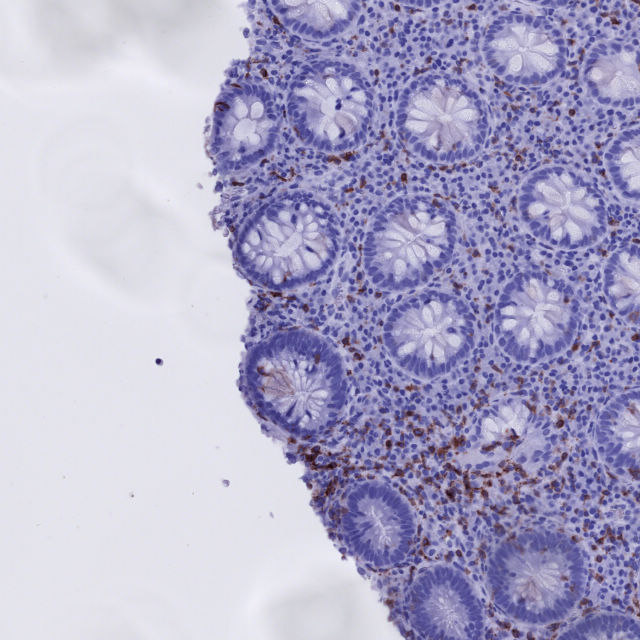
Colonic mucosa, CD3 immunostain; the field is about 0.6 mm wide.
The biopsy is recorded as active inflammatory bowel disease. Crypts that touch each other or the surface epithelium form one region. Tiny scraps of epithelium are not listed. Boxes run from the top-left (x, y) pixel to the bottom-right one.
Epithelium:
(208, 82) to (282, 173)
(271, 0) to (361, 39)
(287, 59) to (376, 152)
(396, 73) to (490, 162)
(481, 11) to (568, 87)
(584, 40) to (639, 108)
(235, 191) to (340, 291)
(363, 195) to (461, 291)
(519, 166) to (609, 249)
(604, 246) to (639, 325)
(606, 128) to (639, 201)
(243, 328) to (348, 441)
(383, 289) to (475, 378)
(495, 270) to (581, 361)
(340, 482) to (416, 566)
(451, 395) to (559, 470)
(595, 391) to (639, 481)
(408, 565) to (485, 639)
(486, 527) to (587, 625)
(558, 614) to (639, 639)
Epithelium makes up about 45% of the tissue, in 20 regions, 7 cut by the border.